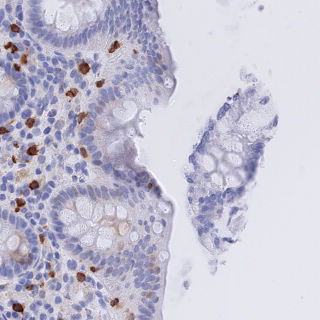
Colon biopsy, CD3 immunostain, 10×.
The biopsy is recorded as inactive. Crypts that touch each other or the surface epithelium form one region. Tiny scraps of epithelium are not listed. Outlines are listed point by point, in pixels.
Epithelium:
0,58 0,125 15,118 21,111 29,96 29,87 24,73 14,64
27,0 27,28 43,45 59,52 103,49 115,57 77,134 86,159 108,180 63,188 49,205 51,228 65,252 117,296 127,296 131,304 123,319 163,319 175,205 136,161 133,140 144,137 141,112 167,106 177,86 159,2 58,0 72,5 79,22 64,31 47,22 46,0
256,84 239,89 210,116 187,158 190,169 184,179 193,211 190,223 199,244 213,257 239,241 236,234 245,228 244,208 239,203 255,181 276,127 274,121 250,126 252,116 270,103
0,206 0,279 12,279 39,263 40,242 27,220
Epithelium makes up about 65% of the tissue, in 4 regions, 3 cut by the border.